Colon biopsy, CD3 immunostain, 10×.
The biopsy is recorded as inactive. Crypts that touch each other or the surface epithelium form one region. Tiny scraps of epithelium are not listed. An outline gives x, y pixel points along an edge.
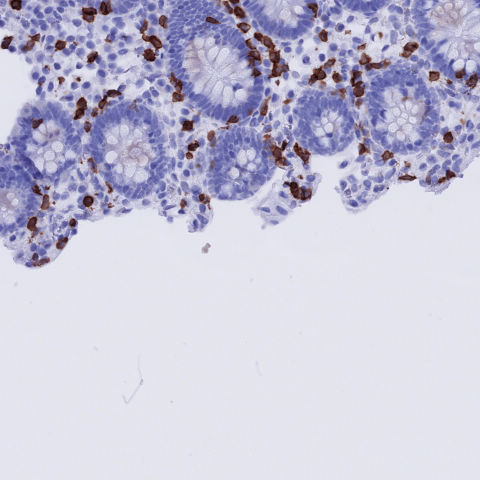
Epithelium:
(58, 104) (29, 103) (20, 113) (13, 156) (0, 163) (0, 236) (24, 229) (41, 211) (40, 181) (57, 183) (82, 162) (82, 133)
(67, 0) (101, 18) (127, 16) (145, 0)
(124, 102) (96, 118) (88, 147) (92, 163) (106, 185) (135, 202) (159, 187) (166, 176) (167, 134) (150, 109)
(169, 0) (166, 52) (171, 81) (205, 117) (244, 122) (264, 92) (256, 50) (220, 0)
(243, 0) (256, 22) (277, 38) (292, 39) (306, 34) (317, 16) (317, 0)
(310, 92) (296, 109) (300, 140) (313, 154) (334, 156) (342, 153) (355, 138) (351, 106) (335, 91)
(336, 0) (349, 10) (361, 13) (381, 9) (389, 0)
(399, 67) (372, 81) (366, 110) (374, 138) (384, 148) (408, 155) (429, 147) (441, 125) (441, 103) (417, 70)
(415, 0) (411, 12) (416, 38) (434, 69) (450, 81) (479, 84) (479, 0)
(272, 141) (244, 129) (233, 129) (213, 141) (208, 151) (208, 186) (221, 201) (237, 201) (258, 191) (276, 167) (276, 148)
Epithelium makes up about 45% of the tissue, in 10 regions, 6 cut by the border.